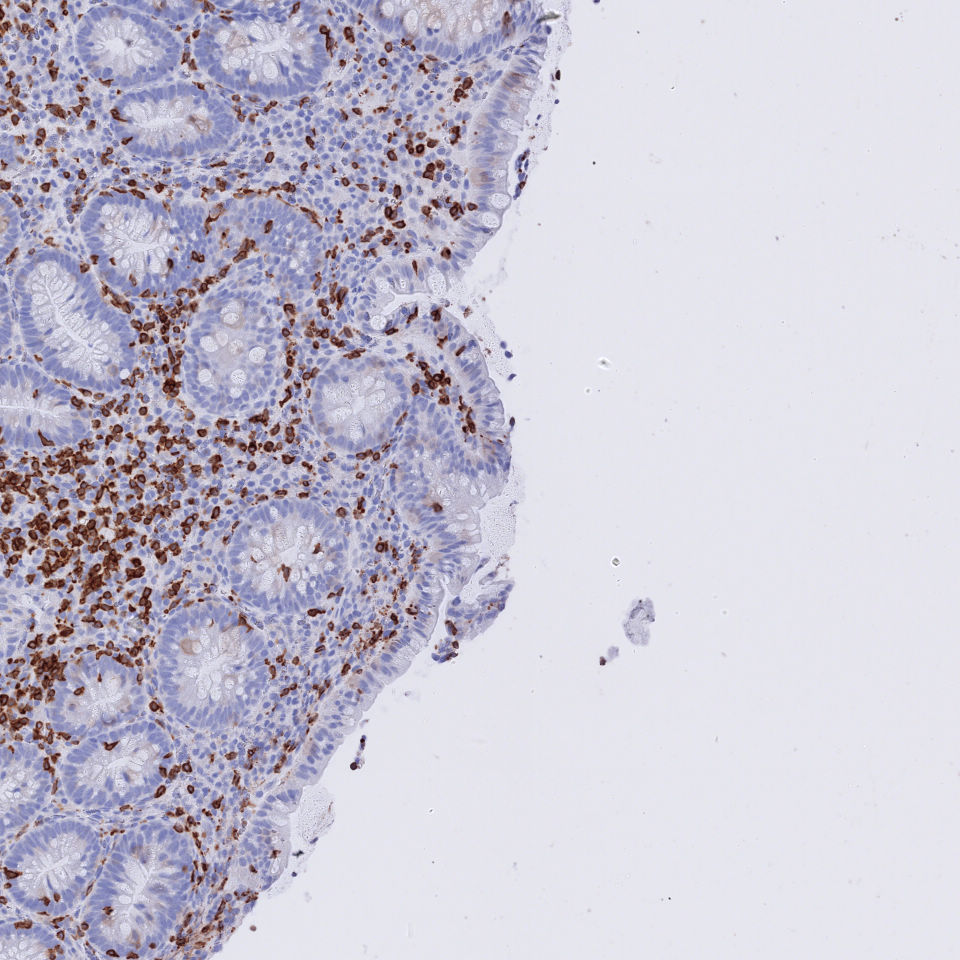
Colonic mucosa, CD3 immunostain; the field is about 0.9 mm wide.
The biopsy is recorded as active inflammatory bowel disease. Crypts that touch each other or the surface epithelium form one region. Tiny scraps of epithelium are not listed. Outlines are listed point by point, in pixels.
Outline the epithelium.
80,24 76,46 85,69 110,87 129,89 168,76 177,68 181,56 181,45 175,35 138,12 183,21 190,18 202,3 201,0 105,0 108,5 92,9
237,122 214,94 186,82 129,91 111,112 111,126 122,146 151,159 200,156 221,148 236,133
211,0 228,13 204,26 195,55 221,85 285,99 313,90 328,74 332,34 317,0
538,0 345,0 383,34 440,60 468,63 513,42 518,47 476,118 470,144 472,196 453,239 438,253 383,263 367,277 358,298 355,319 364,333 421,337 448,358 475,416 478,442 467,446 436,401 413,396 391,486 405,518 430,545 430,552 415,580 401,629 325,703 295,766 259,804 228,858 232,876 261,892 273,890 294,853 289,815 298,807 305,813 304,788 319,782 378,694 429,646 446,593 444,625 451,642 459,645 494,623 515,586 512,578 501,577 510,557 489,543 481,544 480,511 503,494 516,470 511,442 515,425 489,375 488,354 476,334 436,303 403,303 388,314 383,311 396,295 430,292 434,275 440,275 446,285 461,279 518,199 526,176 517,175 511,194 509,162 542,84 540,70 553,32 548,22 555,16
1,195 0,262 13,252 20,238 20,216 17,208
33,255 14,279 26,346 73,385 104,393 127,386 136,371 136,338 114,297 65,252; excluding 57,283 61,284 61,287 66,294 60,306 67,310 68,316 78,316 82,320 82,328 88,331 85,339 88,347 92,351 93,358 90,363 82,356 77,359 73,358 73,354 79,349 79,345 67,333 63,333 59,336 57,335 61,326 56,319 56,312 49,296
96,197 80,229 107,283 147,298 178,293 207,274 219,279 190,337 186,390 211,414 246,409 277,371 276,328 261,293 276,283 296,300 313,288 325,248 315,214 270,196 216,205 123,189
0,368 0,446 50,449 78,444 85,437 89,412 72,391 29,365
2,279 0,279 0,354 10,343 15,322 15,308 10,298 10,291
390,359 378,354 342,356 317,377 309,420 330,448 358,454 389,438 407,405 405,374
272,500 234,534 228,553 229,580 246,604 295,614 315,606 338,584 347,564 349,540 335,517 317,504
207,603 164,626 157,648 158,673 167,707 180,721 197,729 235,727 260,700 270,678 271,654 243,615
27,744 0,745 0,838 23,829 44,805 52,787 53,768 46,757
91,655 63,669 46,715 70,746 60,767 67,795 84,808 111,811 160,785 173,763 172,744 161,726 137,719 146,695 136,670
89,825 74,819 55,821 28,832 11,848 2,874 14,901 46,916 75,906 103,855 104,839
177,826 151,822 116,841 83,920 89,938 105,954 128,959 151,954 189,908 198,887 189,835
0,926 0,959 70,959 57,935 38,923 21,920
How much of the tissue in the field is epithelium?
About 45%.